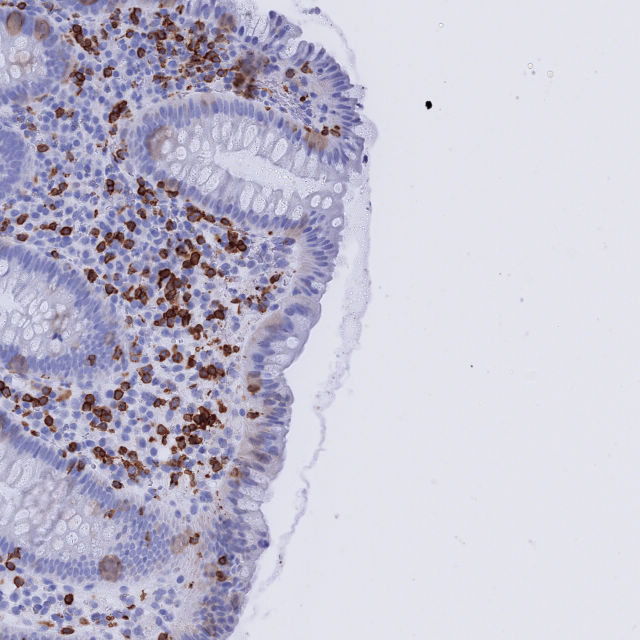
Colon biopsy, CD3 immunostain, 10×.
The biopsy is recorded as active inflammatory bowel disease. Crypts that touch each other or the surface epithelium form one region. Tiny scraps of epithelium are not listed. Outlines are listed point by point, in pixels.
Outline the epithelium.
0,125 0,200 2,200 20,181 33,158 21,136
18,10 0,9 0,107 27,103 51,90 76,56 49,21
52,0 82,17 136,6 211,22 309,77 328,103 331,126 324,133 247,99 201,94 149,109 118,135 138,173 245,230 283,234 298,246 285,306 255,330 244,351 244,389 254,413 217,513 205,521 128,494 86,458 44,442 0,406 0,559 77,586 144,586 188,569 183,626 152,639 229,639 273,543 262,506 286,460 295,396 285,370 321,319 321,300 335,278 349,225 346,198 369,164 377,126 363,113 364,87 274,9 260,14 236,0
0,238 0,364 21,378 79,389 123,371 119,311 68,261
0,621 0,639 108,639 87,635 28,630
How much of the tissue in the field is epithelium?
About 50%.